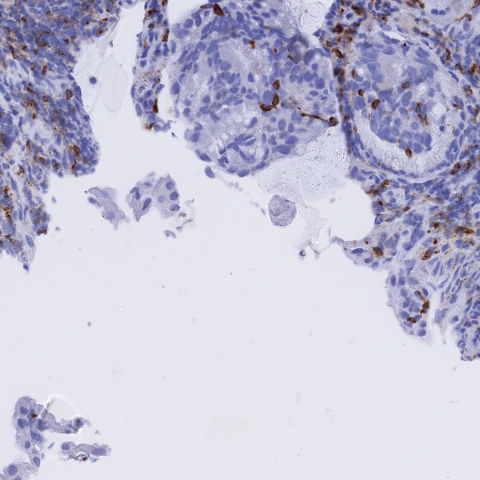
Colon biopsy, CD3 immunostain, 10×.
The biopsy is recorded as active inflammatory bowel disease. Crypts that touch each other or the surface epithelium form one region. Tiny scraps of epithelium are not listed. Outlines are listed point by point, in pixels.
Epithelium:
174,25 169,93 200,161 253,177 327,146 337,128 330,70 289,0 207,0
379,30 360,44 351,75 354,136 379,168 416,181 435,179 461,154 466,99 434,53
424,13 429,18 450,22 464,12 475,0 422,0
88,190 92,194 88,198 88,201 94,205 102,207 102,215 106,219 115,224 119,220 125,218 114,202 112,191 109,188 99,188 95,186
125,196 125,201 137,222 152,207 155,207 163,218 178,219 186,215 181,209 177,184 168,173 156,177 154,171 149,172 138,180
411,257 401,264 391,282 400,305 401,327 413,333 425,333 431,301 437,295 438,306 432,324 442,335 449,326 461,348 461,357 479,357 478,259 464,251 435,258
423,206 413,208 399,218 400,224 410,231 408,237 399,248 399,252 402,254 413,248 417,241 426,233 426,228 423,225 425,213
90,421 81,416 68,420 62,418 58,421 47,406 29,396 19,398 15,404 11,422 15,430 15,445 27,455 28,460 16,459 2,470 0,479 28,479 31,474 38,472 41,461 45,457 44,445 47,439 44,433 46,431 65,435 75,434 85,425 90,426
60,447 60,452 63,455 78,462 85,462 87,460 95,462 101,456 108,456 111,451 106,444 83,443 76,445 72,441 66,441
Epithelium makes up about 50% of the tissue, in 9 regions, 4 cut by the border.